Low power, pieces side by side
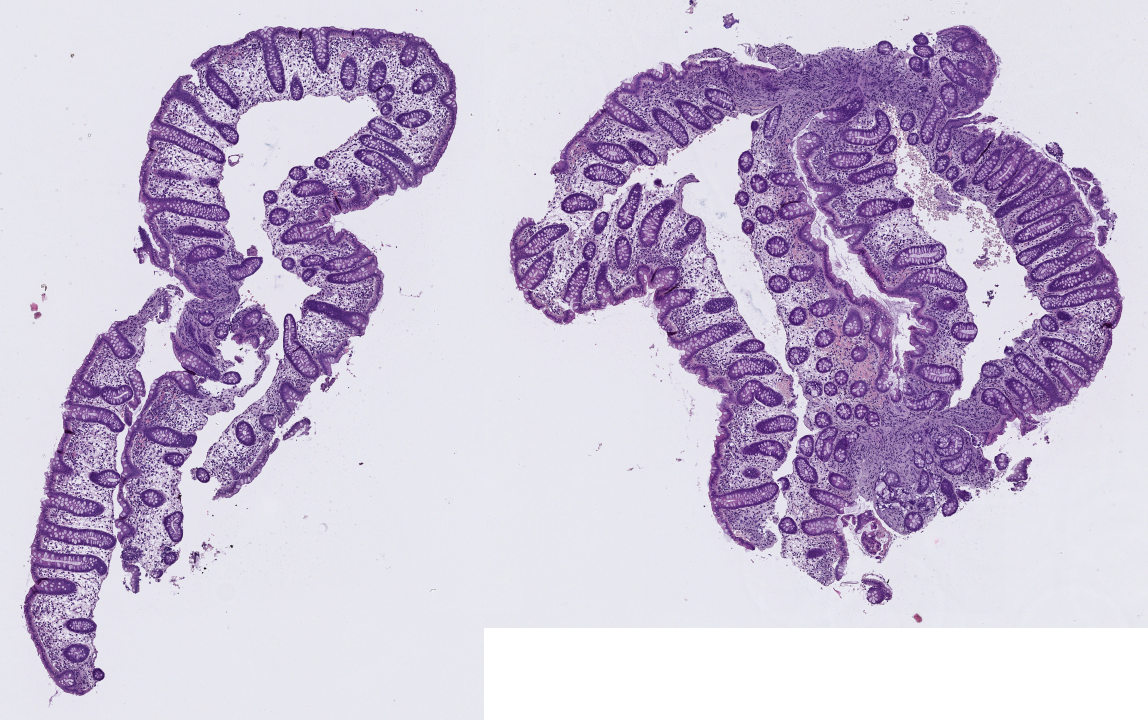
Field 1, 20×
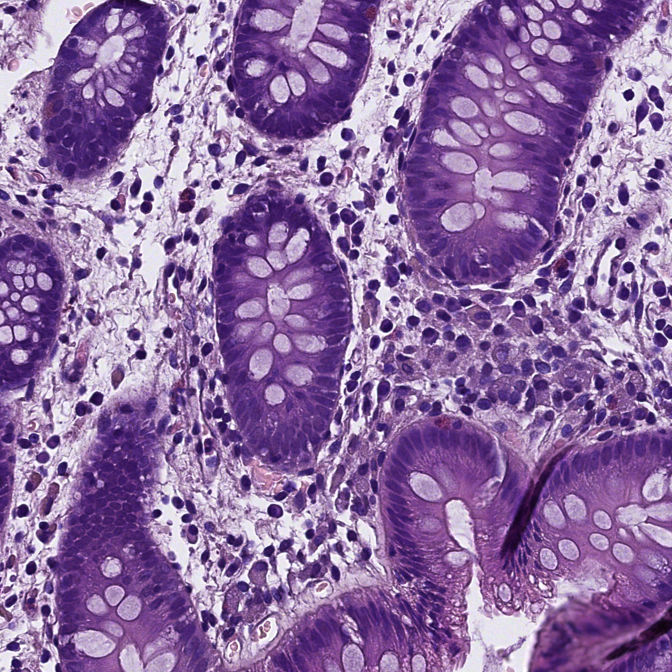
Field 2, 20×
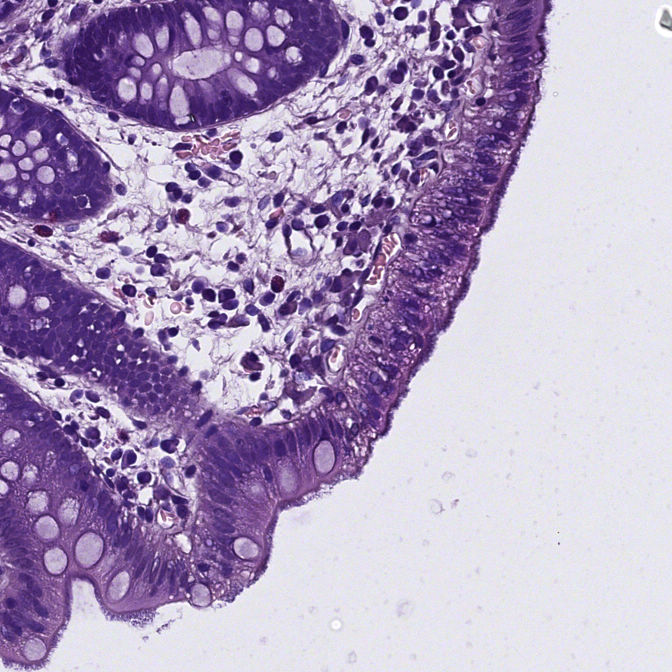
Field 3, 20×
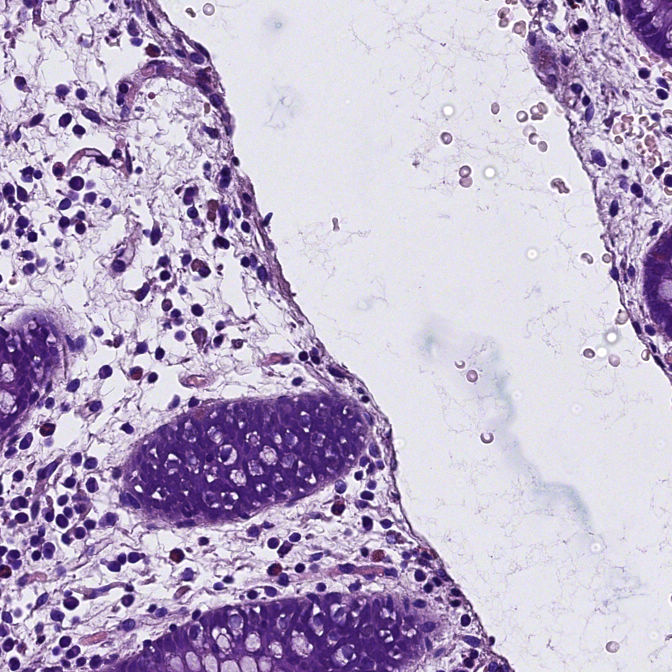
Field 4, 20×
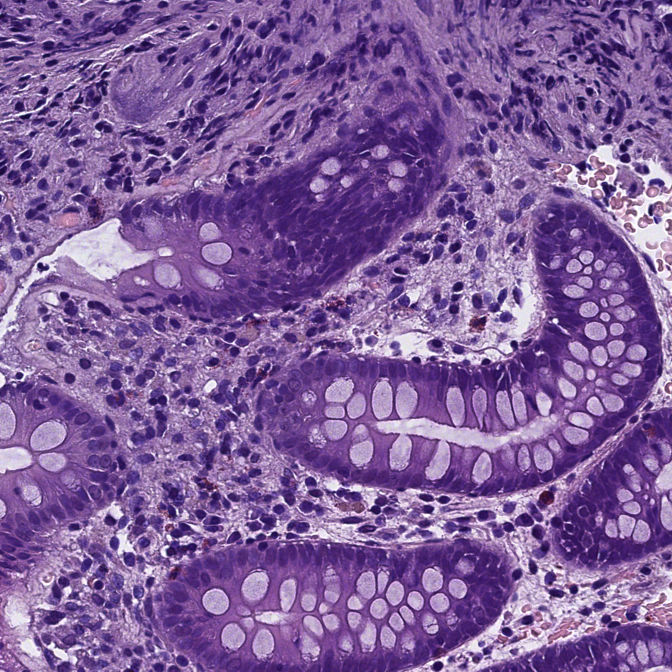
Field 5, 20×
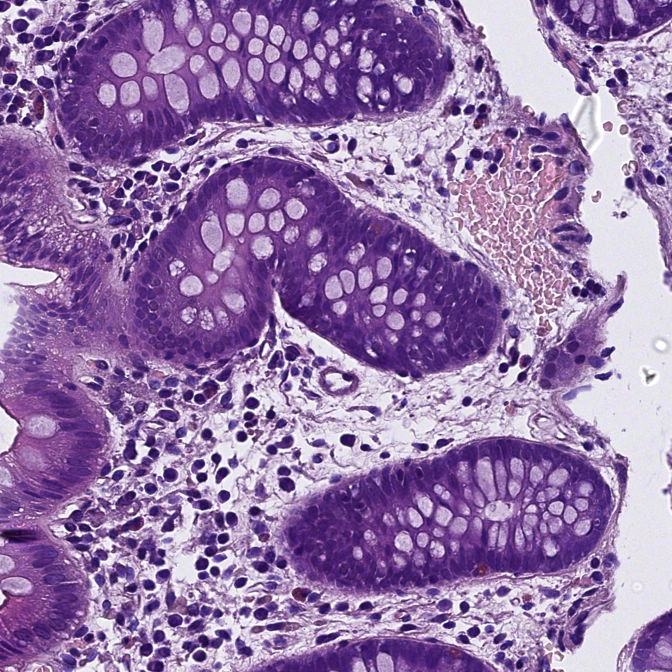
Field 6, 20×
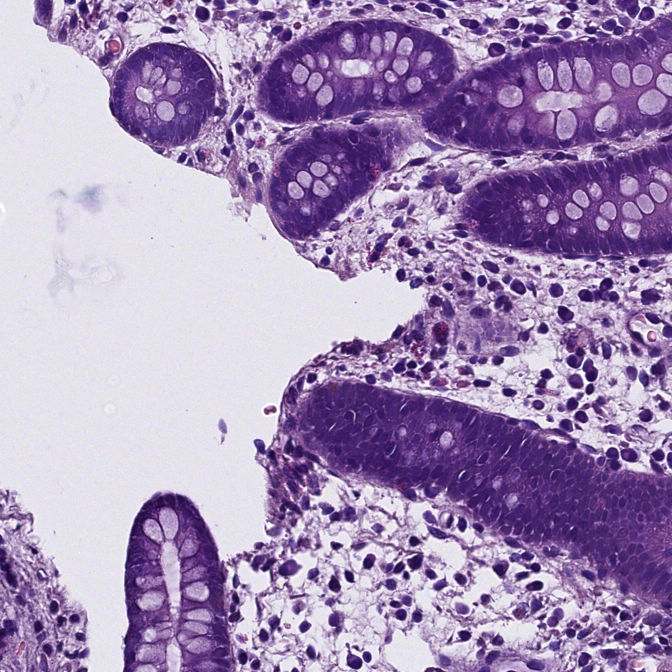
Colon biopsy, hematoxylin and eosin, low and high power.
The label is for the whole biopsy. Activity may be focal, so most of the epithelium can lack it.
Inactive: the epithelium is free of neutrophils.